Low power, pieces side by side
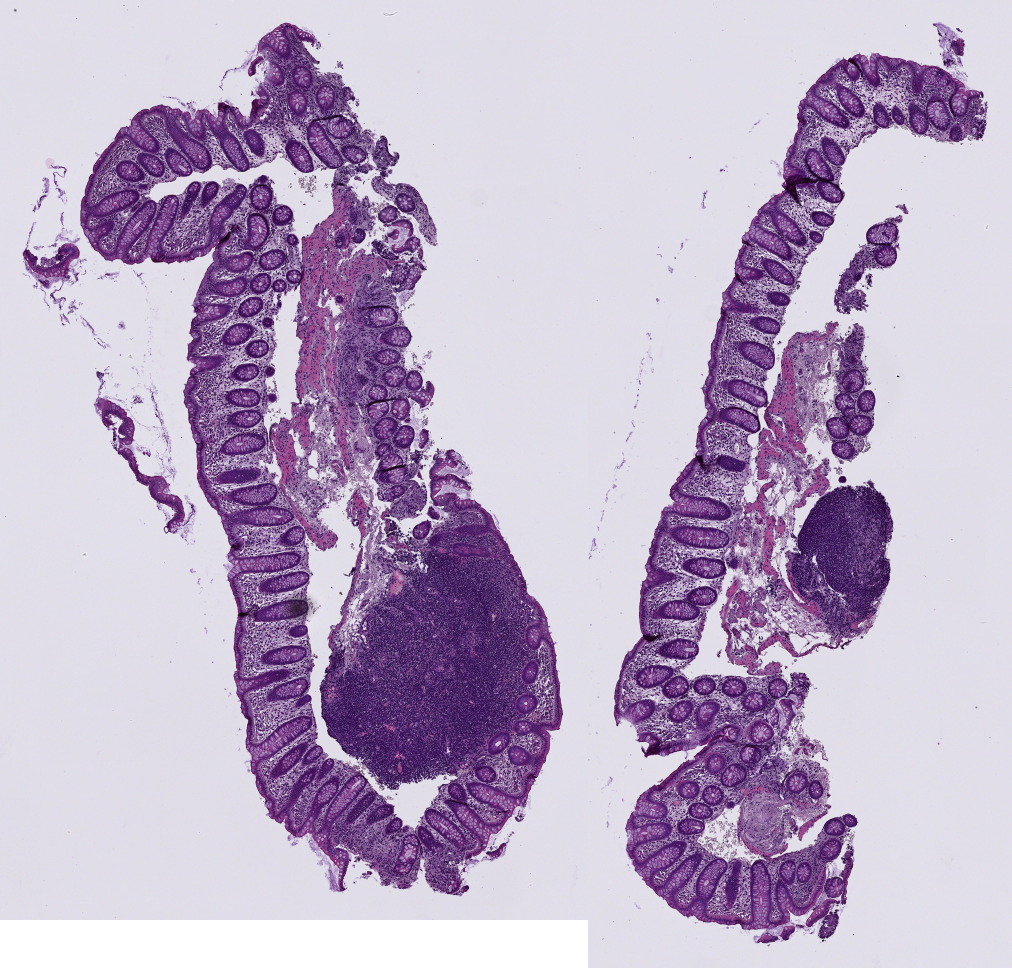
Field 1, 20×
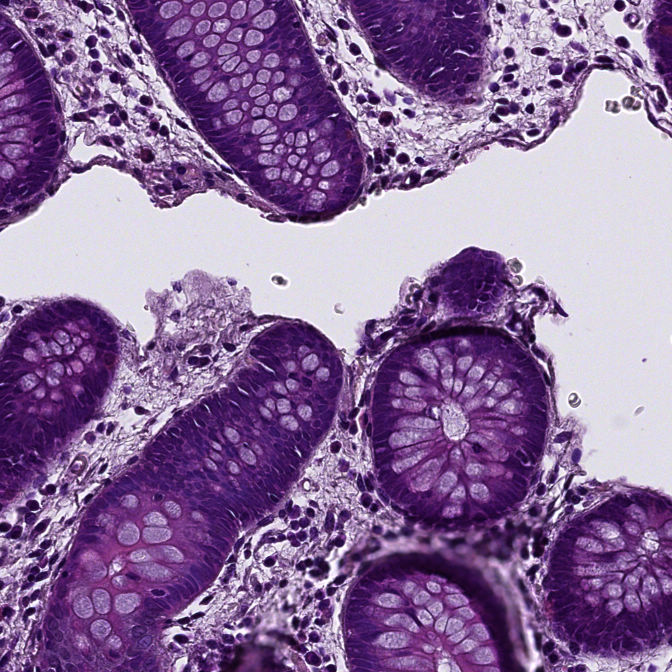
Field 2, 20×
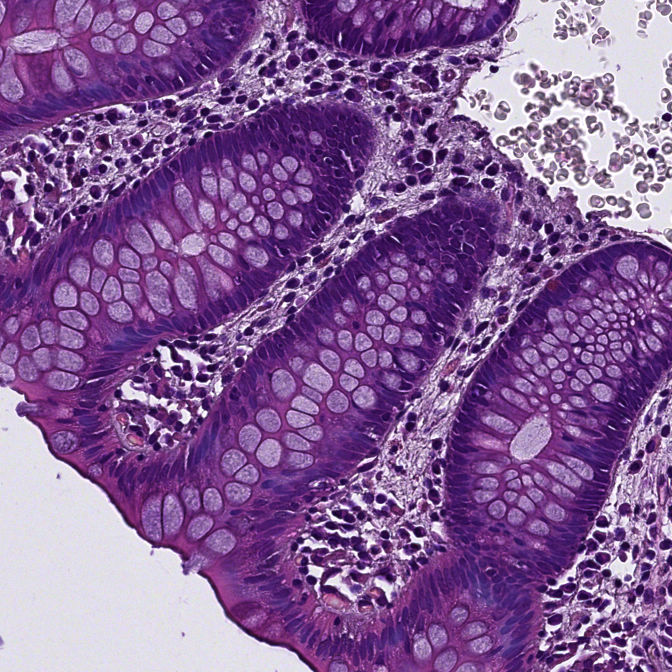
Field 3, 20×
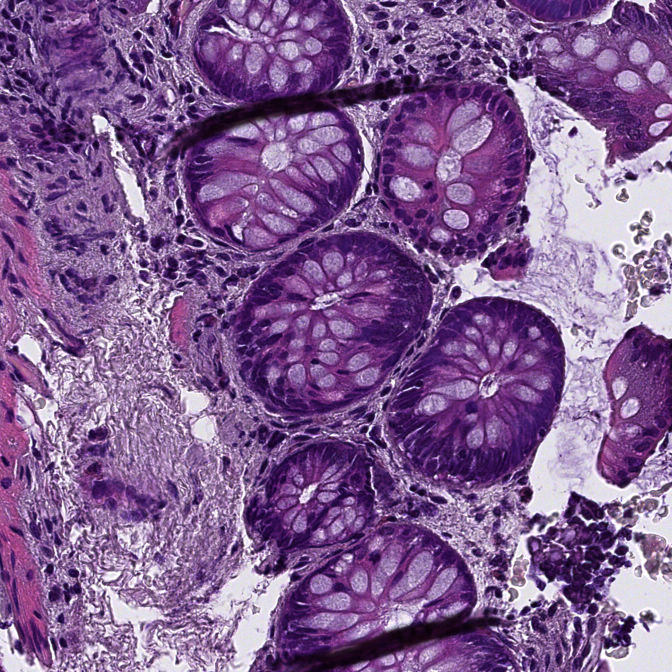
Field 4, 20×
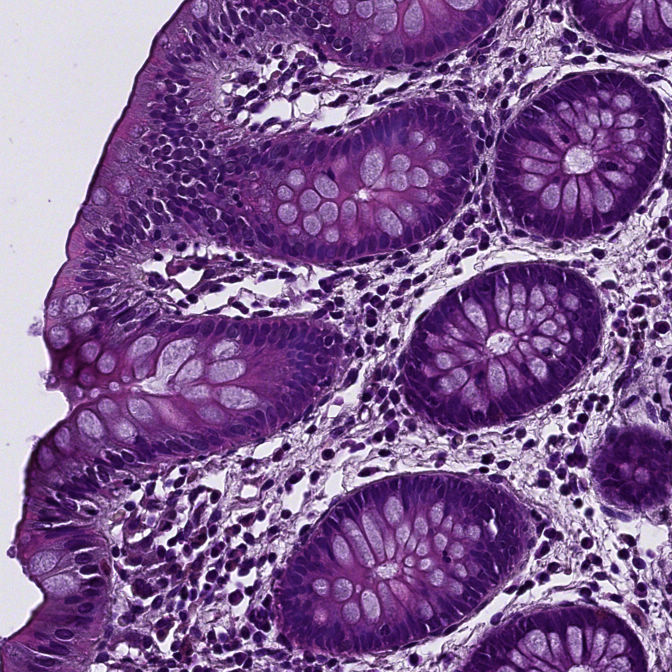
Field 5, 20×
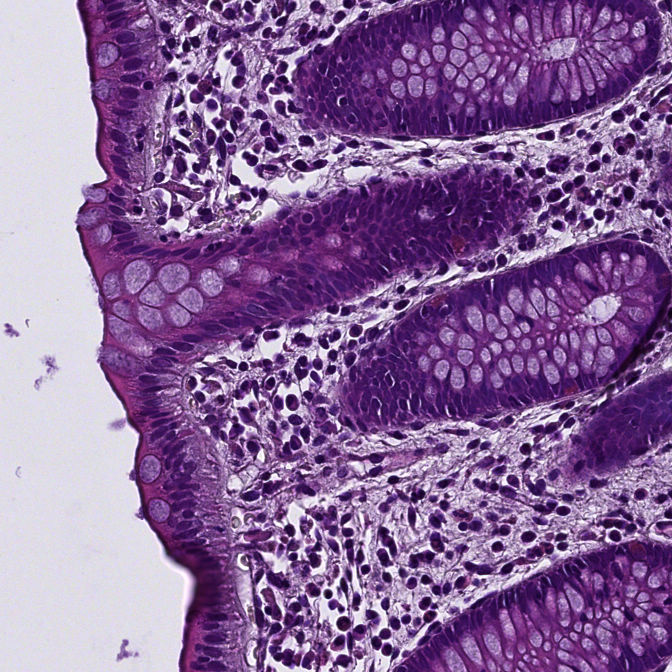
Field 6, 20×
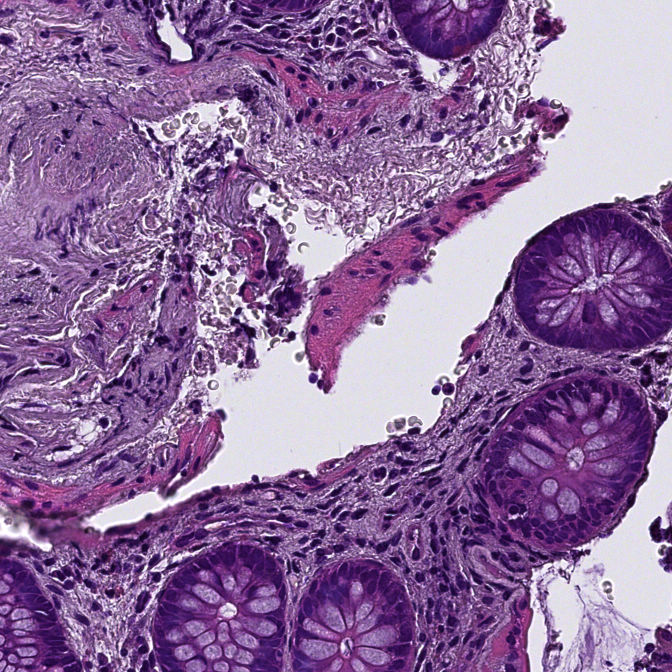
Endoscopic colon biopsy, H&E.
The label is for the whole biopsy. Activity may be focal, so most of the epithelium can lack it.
Colonic mucosa without active inflammation.